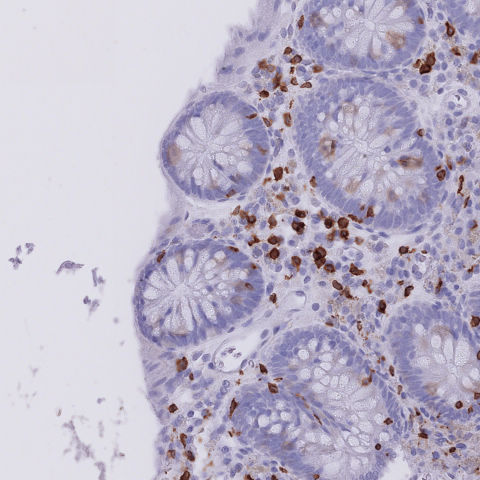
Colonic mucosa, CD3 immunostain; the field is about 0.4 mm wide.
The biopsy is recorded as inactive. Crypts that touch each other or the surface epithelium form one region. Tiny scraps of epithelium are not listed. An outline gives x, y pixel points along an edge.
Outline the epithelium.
231,90 212,92 189,105 159,146 161,167 172,184 203,203 226,203 244,196 262,180 271,161 264,118
307,0 296,24 299,47 346,73 323,78 291,113 291,139 309,185 358,225 412,230 447,198 446,170 416,104 368,73 412,59 427,38 417,0
441,0 442,8 449,21 458,31 479,40 479,0
262,268 241,249 219,240 189,241 158,251 135,279 135,327 159,349 200,347 260,309 266,295
288,331 268,350 268,375 243,386 228,408 236,439 298,479 383,479 407,436 397,395 340,332 319,324
479,283 468,294 467,320 439,303 416,301 399,308 385,330 411,399 450,428 479,420
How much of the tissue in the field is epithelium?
About 50%.